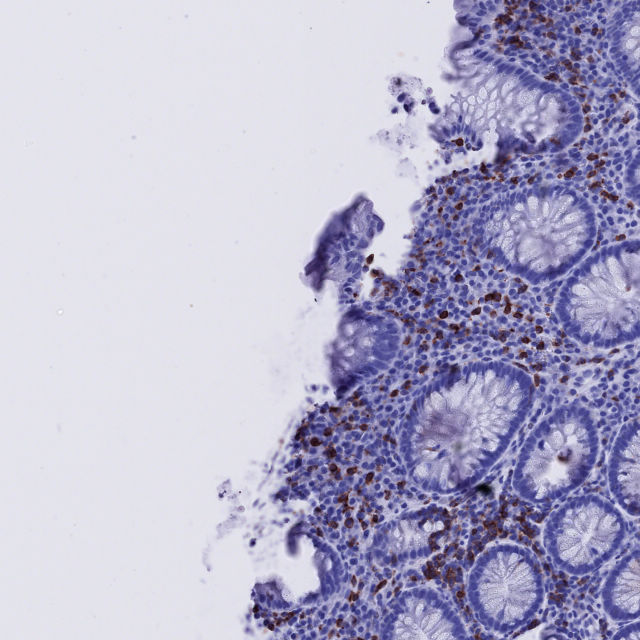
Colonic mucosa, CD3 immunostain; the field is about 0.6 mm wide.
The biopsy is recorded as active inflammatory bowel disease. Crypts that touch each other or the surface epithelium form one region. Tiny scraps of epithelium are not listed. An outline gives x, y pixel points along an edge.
Epithelium:
455,0 448,78 460,89 430,125 432,138 438,143 457,138 469,151 479,152 485,134 494,132 494,146 502,154 546,153 570,145 583,126 581,108 572,95 482,45 486,26 503,0
631,0 612,18 610,54 632,91 639,97 639,0
361,197 343,214 342,225 321,240 316,259 308,266 315,286 334,284 337,304 346,311 331,344 329,377 337,398 379,373 394,358 400,343 400,331 394,322 355,307 361,294 363,253 383,227 374,206
561,184 525,188 481,209 472,224 476,248 532,283 565,273 594,242 596,217 582,196
639,240 605,248 566,281 557,312 578,341 612,348 639,338; excluding 609,258 614,258 616,260 620,272 620,277 626,284 626,287 628,289 634,288 636,290 635,295 629,301 620,298 611,291 611,287 613,285 613,277 609,271
639,152 629,164 625,175 627,193 639,205
528,375 501,362 471,362 427,385 400,427 411,480 438,494 480,480 532,411 535,386
448,511 425,507 389,521 376,532 369,552 386,565 426,558 449,541 452,522
585,408 561,407 527,439 513,475 522,497 551,505 587,479 598,456 596,424; excluding 555,457 560,463 568,468 568,478 566,480 561,480 558,485 549,484 546,487 546,491 543,495 538,498 537,495 539,491 539,485 535,482 535,480 546,472 550,462
595,495 578,496 568,502 545,531 546,545 555,562 572,574 598,569 626,538 622,515
634,422 625,428 616,441 609,462 608,478 621,507 633,515 639,515 639,422
300,525 294,526 289,531 286,549 291,556 297,557 301,553 302,540 305,539 311,543 314,550 311,562 316,570 319,586 317,589 311,590 300,596 296,601 293,601 286,597 289,591 282,580 267,579 260,581 254,589 255,595 272,609 282,610 293,606 314,604 328,599 343,590 345,581 343,578 343,562 332,547
380,631 380,639 416,639 418,629 429,639 470,639 450,605 426,588 406,590 399,596
499,545 477,561 469,577 468,597 485,625 512,634 529,625 542,606 544,577 527,551 516,545
639,548 615,566 602,591 605,610 615,620 630,623 612,639 639,639
Epithelium makes up about 40% of the tissue, in 15 regions, 7 cut by the border.